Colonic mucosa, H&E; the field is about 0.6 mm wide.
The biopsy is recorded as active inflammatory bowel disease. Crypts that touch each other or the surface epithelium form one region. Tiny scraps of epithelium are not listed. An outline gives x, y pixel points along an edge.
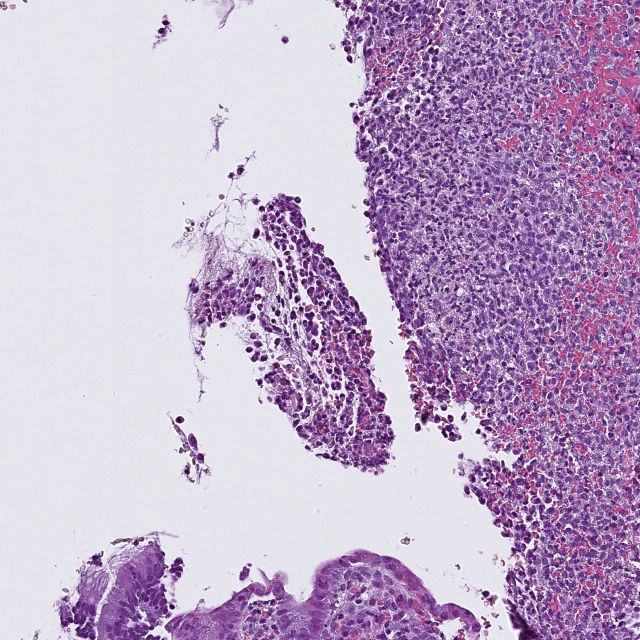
Epithelium:
(163, 551) (150, 546) (119, 568) (97, 621) (97, 603) (108, 576) (102, 570) (98, 573) (82, 570) (76, 603) (69, 605) (66, 596) (61, 600) (61, 625) (64, 628) (70, 623) (76, 624) (76, 634) (83, 638) (143, 639) (168, 609) (162, 587) (166, 566)
(480, 629) (478, 621) (466, 608) (454, 604) (439, 606) (420, 579) (403, 563) (364, 550) (352, 550) (328, 563) (319, 563) (314, 568) (312, 592) (304, 601) (297, 601) (286, 591) (285, 573) (278, 571) (269, 579) (262, 571) (264, 583) (254, 581) (213, 610) (196, 610) (179, 615) (167, 626) (174, 639) (241, 639) (241, 618) (249, 599) (253, 595) (262, 598) (273, 595) (281, 639) (318, 639) (333, 606) (344, 570) (354, 563) (363, 563) (395, 573) (431, 618) (459, 619) (473, 633)
Epithelium makes up about 5% of the tissue, in 2 regions, 2 cut by the border.